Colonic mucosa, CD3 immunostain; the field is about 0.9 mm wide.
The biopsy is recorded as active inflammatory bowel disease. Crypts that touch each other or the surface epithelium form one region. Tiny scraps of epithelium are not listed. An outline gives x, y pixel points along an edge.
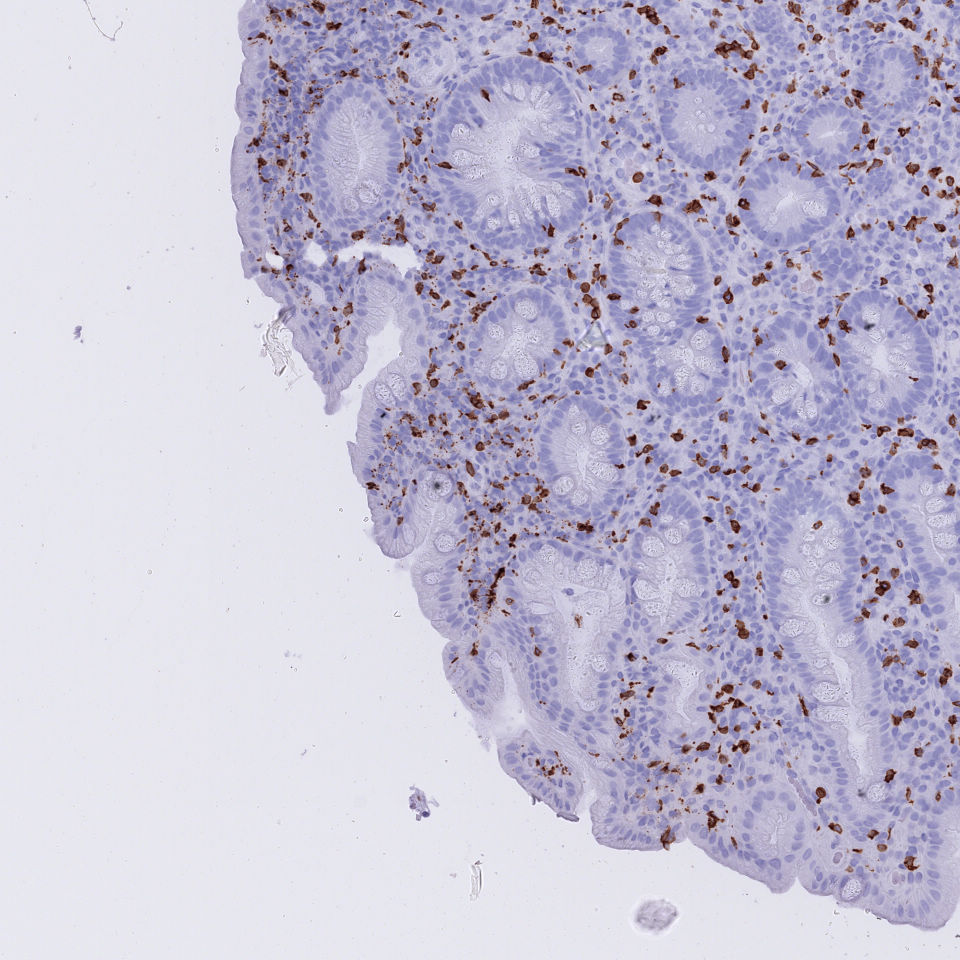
Epithelium:
245,6 238,16 244,57 235,100 240,126 230,162 243,270 279,305 277,321 291,333 291,346 324,395 327,415 339,411 342,392 364,370 367,340 390,320 400,330 399,356 362,394 355,440 347,445 350,466 365,490 372,536 384,556 405,560 417,554 410,569 417,604 447,640 441,654 445,676 477,727 492,721 514,687 528,726 497,747 502,770 534,803 567,821 579,817 585,795 594,791 588,812 592,835 602,846 668,851 688,839 714,862 773,894 798,881 811,895 831,897 891,925 923,932 943,928 959,903 959,785 937,791 929,801 919,885 905,897 887,895 872,857 876,842 895,823 899,748 883,659 857,603 866,550 847,509 821,482 794,479 770,500 763,598 800,687 812,746 830,774 834,810 852,843 843,870 829,865 811,837 805,811 785,787 759,789 729,826 681,812 649,824 629,815 621,784 626,739 612,717 621,655 636,652 659,666 648,699 652,727 681,743 694,743 714,728 717,662 679,641 714,596 704,517 689,494 674,488 656,500 620,559 599,546 534,540 501,572 498,614 480,627 466,615 460,574 474,527 455,473 443,464 417,466 398,514 386,509 380,489 391,426 423,395 434,348 430,316 398,269 381,261 360,275 342,344 332,350 269,262 256,155 267,63 299,51 304,41 269,20 258,5
354,81 328,97 307,150 315,213 330,229 346,232 375,223 392,207 405,168 397,121 373,89
420,0 424,6 431,11 449,12 469,19 483,19 487,17 493,17 506,10 512,0
532,56 487,62 459,81 428,156 449,210 500,253 555,240 589,207 584,111 561,73
597,22 577,33 572,57 578,71 590,83 609,88 629,70 633,44 616,25
669,64 654,92 666,147 692,171 719,174 731,169 751,150 761,121 760,106 749,89 720,64
846,104 824,100 811,106 792,131 803,159 768,156 743,182 736,197 739,218 766,247 804,245 842,215 841,192 828,174 848,165 863,143 860,117
755,6 751,11 750,26 761,47 772,59 795,60 800,55 796,25 774,3
902,44 869,50 852,75 853,96 880,124 902,121 925,99 929,86 925,58
635,213 607,250 606,315 639,360 652,399 670,413 702,417 732,378 731,350 710,315 703,246 677,216
813,253 809,263 811,271 830,283 849,287 862,278 864,260 855,244 830,240
538,287 499,300 471,328 467,372 474,384 512,402 528,397 556,372 573,344 564,306
924,322 877,288 842,306 828,338 804,318 782,314 754,341 753,396 772,420 808,436 831,438 861,417 911,421 937,377
572,394 547,413 539,428 538,471 552,504 567,518 584,523 609,520 625,507 628,449 623,427 597,398
904,452 883,470 879,491 922,582 921,610 941,635 940,652 959,667 959,491 933,456
Epithelium makes up about 50% of the tissue, in 15 regions, 3 cut by the border.